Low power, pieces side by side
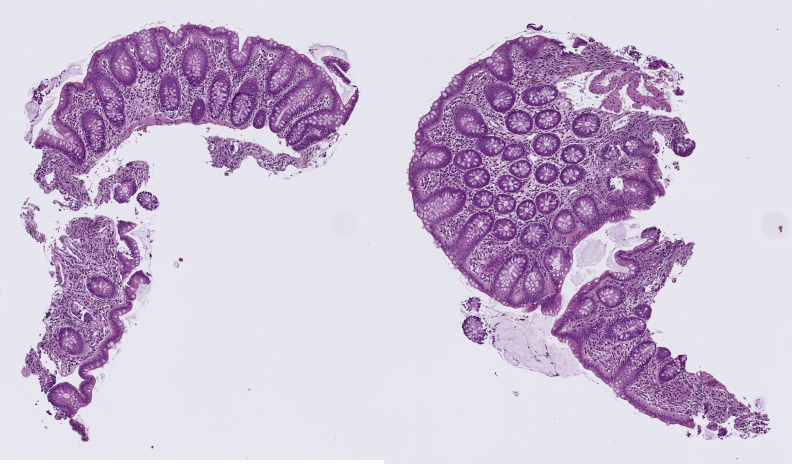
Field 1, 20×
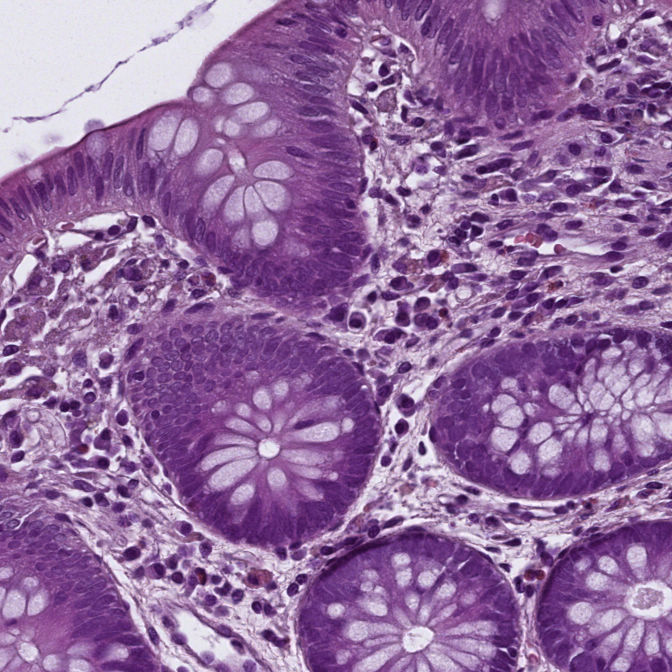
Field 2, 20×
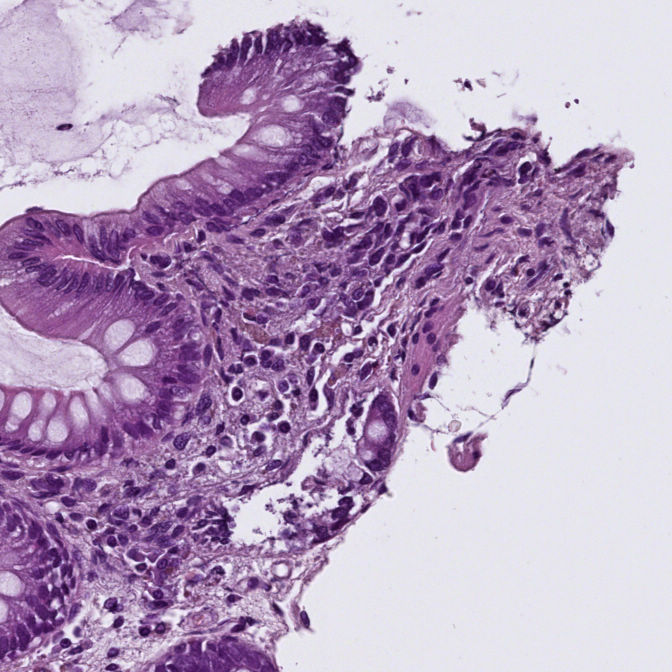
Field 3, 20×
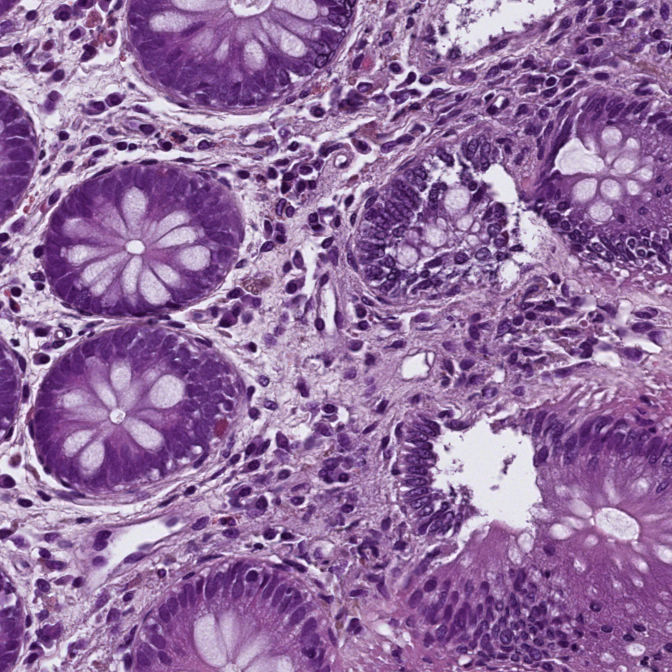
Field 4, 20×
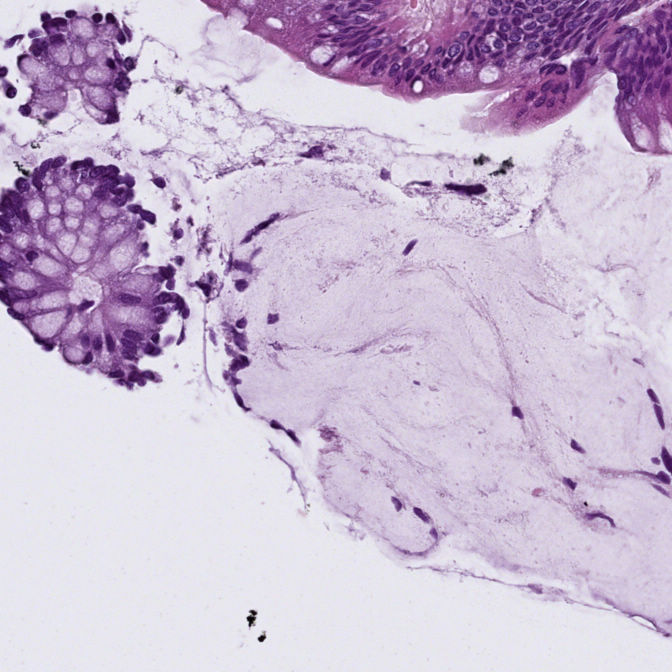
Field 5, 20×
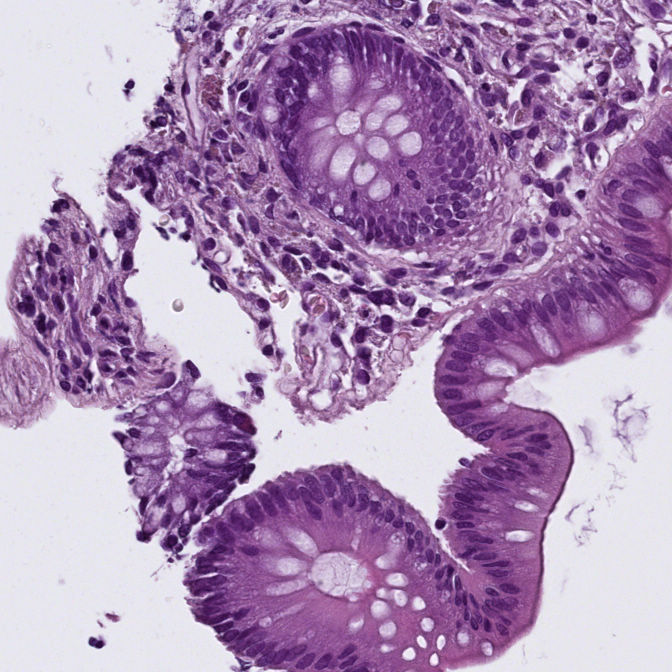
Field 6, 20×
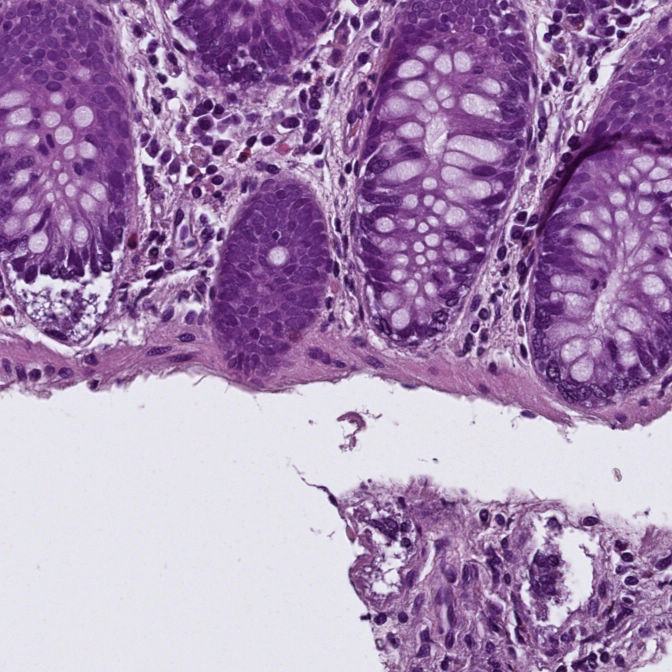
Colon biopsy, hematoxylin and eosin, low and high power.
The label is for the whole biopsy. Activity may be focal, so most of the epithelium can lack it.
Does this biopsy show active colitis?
Inactive: the epithelium is free of neutrophils.